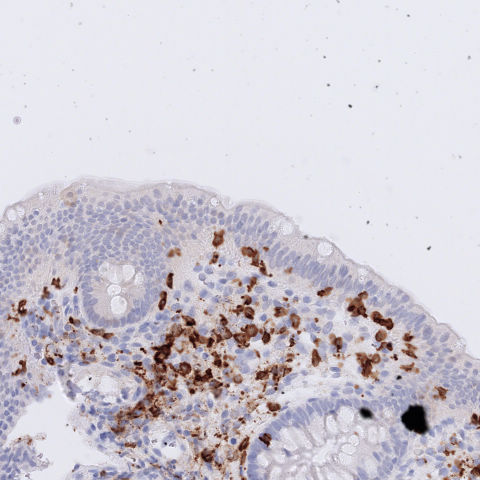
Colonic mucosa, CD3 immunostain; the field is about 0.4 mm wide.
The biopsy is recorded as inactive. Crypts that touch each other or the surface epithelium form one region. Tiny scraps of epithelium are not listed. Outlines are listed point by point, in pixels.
Epithelium makes up about 50% of the tissue, in 1 region, 1 cut by the border.
Epithelium:
2,213 0,479 32,479 32,471 50,465 32,436 7,441 26,407 50,395 52,382 19,337 16,311 25,297 48,284 68,285 90,325 119,330 143,321 204,252 366,314 395,343 396,370 374,398 314,396 268,422 249,447 246,479 388,479 410,445 402,417 415,405 430,421 479,426 479,359 464,339 400,286 263,202 230,205 228,197 176,180 133,186 80,178 39,188